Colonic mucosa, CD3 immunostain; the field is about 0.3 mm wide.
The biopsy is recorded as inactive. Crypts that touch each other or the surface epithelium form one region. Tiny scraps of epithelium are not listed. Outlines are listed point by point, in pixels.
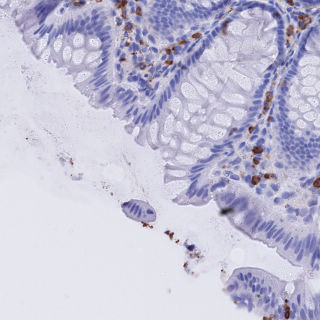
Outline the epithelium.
(0, 0) (0, 11) (35, 58) (46, 51) (47, 63) (63, 68) (97, 107) (111, 109) (136, 143) (160, 154) (163, 182) (177, 191) (175, 203) (203, 206) (212, 200) (236, 230) (302, 269) (286, 280) (240, 267) (224, 288) (231, 301) (262, 319) (319, 319) (319, 289) (310, 284) (319, 276) (319, 230) (293, 225) (241, 187) (211, 175) (263, 109) (285, 54) (279, 11) (270, 3) (240, 3) (146, 104) (114, 74) (116, 33) (103, 7) (61, 18) (55, 15) (59, 0)
(145, 15) (152, 30) (165, 37) (209, 19) (235, 0) (151, 0)
(319, 18) (303, 35) (277, 89) (276, 163) (292, 175) (319, 160)
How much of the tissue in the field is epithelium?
About 70%.